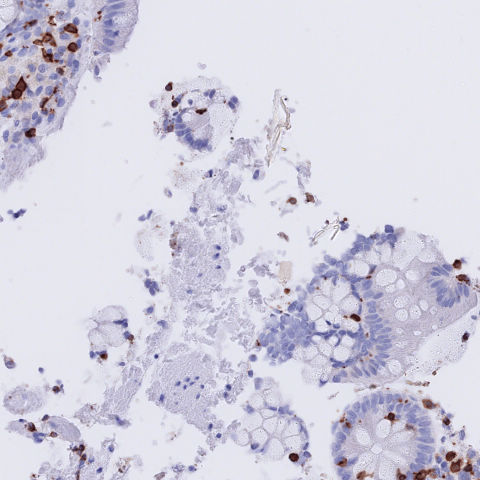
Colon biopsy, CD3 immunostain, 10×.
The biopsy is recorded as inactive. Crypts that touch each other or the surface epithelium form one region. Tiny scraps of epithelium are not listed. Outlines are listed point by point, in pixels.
Epithelium makes up about 40% of the tissue, in 5 regions, 3 cut by the border.
Epithelium:
0,42 20,31 37,27 49,14 52,0 0,0 0,20 4,24 0,29
140,0 99,0 88,66 95,80 101,78 111,55 126,48 139,20
221,87 195,88 187,104 179,107 170,121 172,132 179,143 193,152 201,154 214,150 216,111 210,111 213,106 220,107 223,111 229,109 233,115 239,109 239,100
392,224 358,234 339,257 326,254 255,343 271,366 321,359 320,387 369,388 331,428 338,479 427,477 437,452 435,422 408,391 390,385 416,367 427,338 479,303 461,262 448,262 436,242 418,233 423,246 400,268 396,263 407,255 402,243 411,239
259,378 254,383 254,388 261,395 261,403 255,406 248,402 243,408 248,418 258,414 261,422 252,429 244,427 240,431 247,438 244,446 257,457 268,457 271,455 272,441 277,440 281,445 282,454 307,473 312,454 309,450 309,431 304,420 290,404 269,400 272,390 277,386 276,381